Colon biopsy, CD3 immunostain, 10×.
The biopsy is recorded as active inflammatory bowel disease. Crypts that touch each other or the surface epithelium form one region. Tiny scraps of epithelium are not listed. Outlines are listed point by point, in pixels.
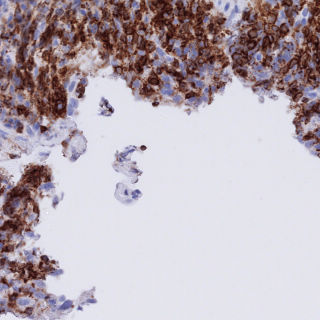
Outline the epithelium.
There is no epithelium in this field.